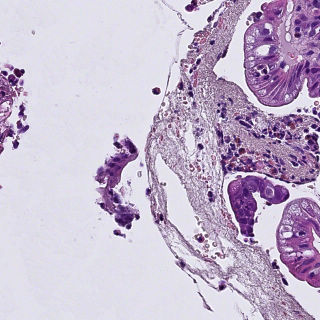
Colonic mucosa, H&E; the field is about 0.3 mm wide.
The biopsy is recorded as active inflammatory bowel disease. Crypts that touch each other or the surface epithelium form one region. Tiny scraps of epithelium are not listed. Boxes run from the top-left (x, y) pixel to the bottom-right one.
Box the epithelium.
(244, 0) to (319, 108)
(227, 176) to (319, 289)
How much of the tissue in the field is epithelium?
About 20%.